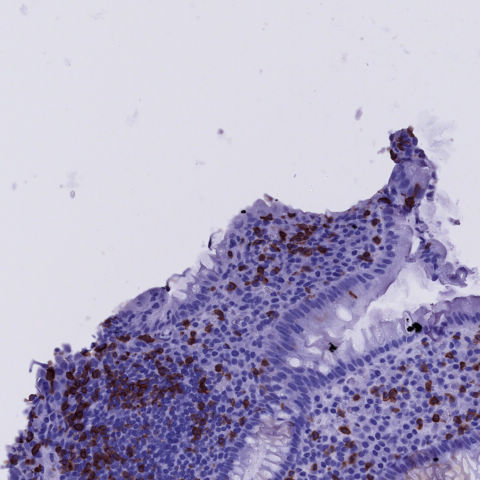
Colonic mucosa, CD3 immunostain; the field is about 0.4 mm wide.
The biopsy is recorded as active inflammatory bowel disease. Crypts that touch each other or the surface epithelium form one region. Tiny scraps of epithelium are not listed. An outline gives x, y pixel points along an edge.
Epithelium:
296,208 279,202 268,205 257,200 241,211 225,232 212,234 206,252 195,267 169,276 162,286 151,287 124,305 126,309 139,313 137,327 142,332 155,334 176,326 182,320 201,315 224,284 226,272 244,245 254,222 265,216 277,217 295,212
425,161 409,156 392,169 374,262 307,296 267,333 259,400 214,479 286,479 319,393 421,338 479,330 479,293 460,291 478,271 452,260 418,212 432,180; excluding 444,289 432,304 421,305 415,310 406,310 400,315 394,315 382,310 370,310 373,303 384,298 396,283 408,273 412,273 418,278 425,279
479,428 406,455 372,479 479,479
Epithelium makes up about 35% of the tissue, in 3 regions, 2 cut by the border.